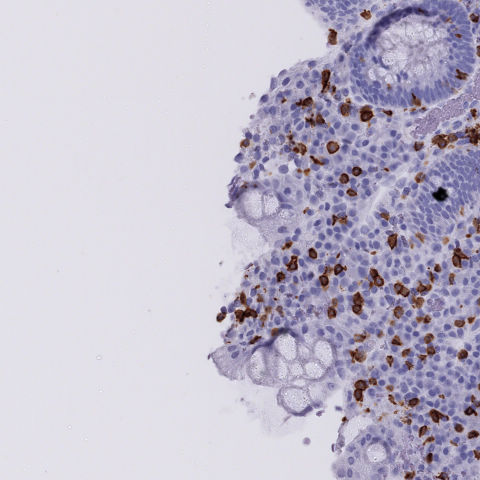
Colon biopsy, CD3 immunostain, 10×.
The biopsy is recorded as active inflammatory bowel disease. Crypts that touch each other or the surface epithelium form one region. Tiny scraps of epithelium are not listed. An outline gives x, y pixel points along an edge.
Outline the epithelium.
(302, 0) (310, 14) (337, 33) (344, 33) (357, 24) (360, 13) (369, 1)
(457, 2) (425, 0) (381, 18) (348, 48) (348, 73) (358, 91) (394, 109) (426, 107) (458, 93) (475, 70) (476, 44)
(237, 186) (230, 194) (230, 201) (238, 216) (250, 225) (280, 238) (298, 224) (304, 193) (289, 177) (247, 181)
(471, 143) (445, 154) (410, 186) (405, 232) (421, 249) (446, 240) (459, 219) (479, 202) (479, 149)
(354, 338) (331, 322) (303, 322) (277, 329) (255, 346) (225, 344) (211, 360) (222, 375) (273, 388) (289, 415) (305, 417) (325, 406) (345, 381)
(391, 431) (377, 424) (359, 433) (333, 466) (336, 477) (388, 479) (397, 459)
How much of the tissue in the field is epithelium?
About 30%.